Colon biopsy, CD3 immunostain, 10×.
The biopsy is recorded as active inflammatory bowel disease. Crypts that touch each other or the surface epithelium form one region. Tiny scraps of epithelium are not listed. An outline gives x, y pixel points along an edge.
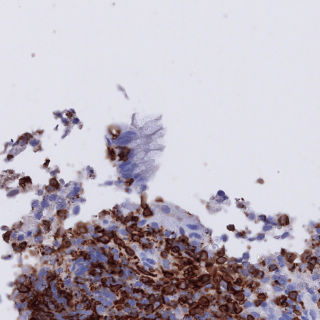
Epithelium:
133,115 128,124 107,128 107,157 120,185 145,198 159,170 156,157 165,149 160,143 165,130 159,117 140,123
Epithelium makes up about 5% of the tissue, in 1 region.